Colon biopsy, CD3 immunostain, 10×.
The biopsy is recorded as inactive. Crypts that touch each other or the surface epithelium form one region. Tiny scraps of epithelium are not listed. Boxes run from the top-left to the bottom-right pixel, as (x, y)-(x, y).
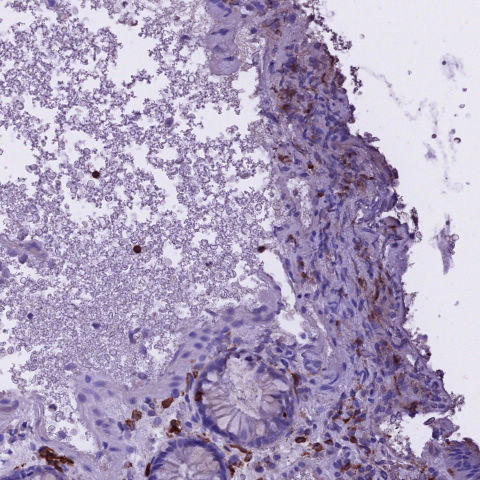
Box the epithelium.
(194, 352)-(297, 450)
(0, 464)-(68, 479)
(145, 437)-(230, 479)
(431, 415)-(479, 479)
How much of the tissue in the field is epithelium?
About 5%.